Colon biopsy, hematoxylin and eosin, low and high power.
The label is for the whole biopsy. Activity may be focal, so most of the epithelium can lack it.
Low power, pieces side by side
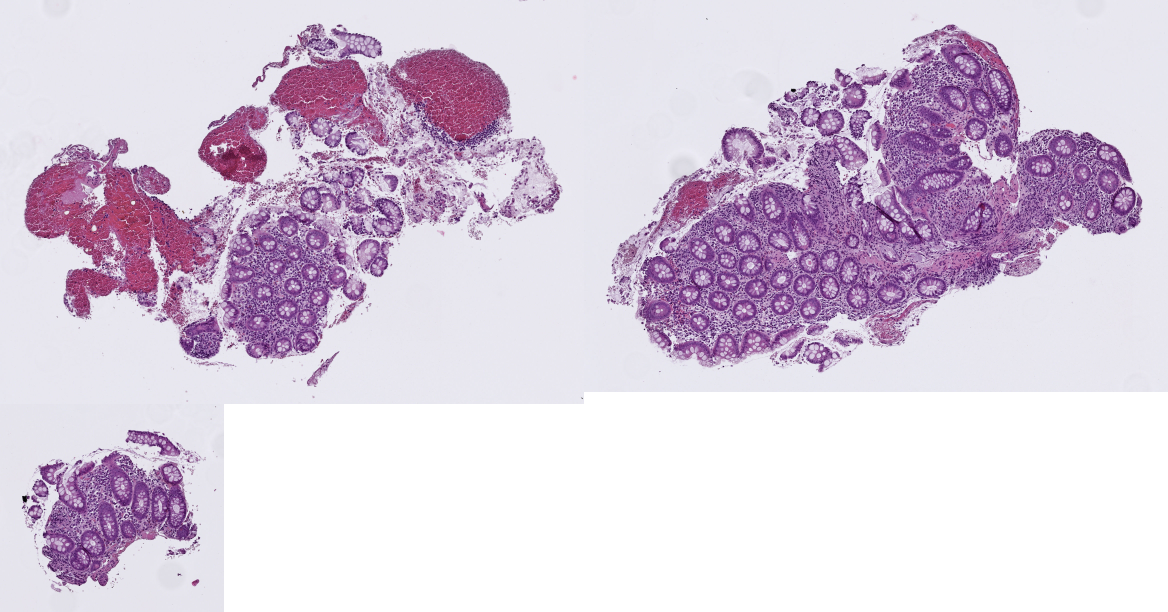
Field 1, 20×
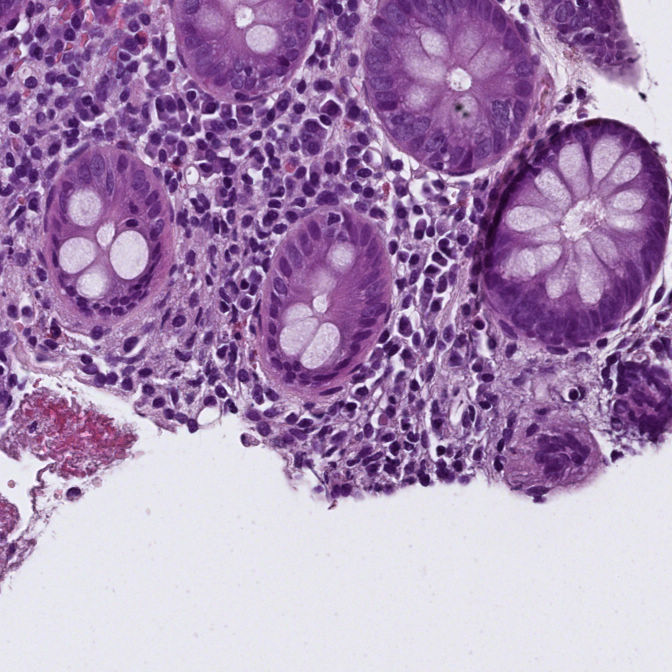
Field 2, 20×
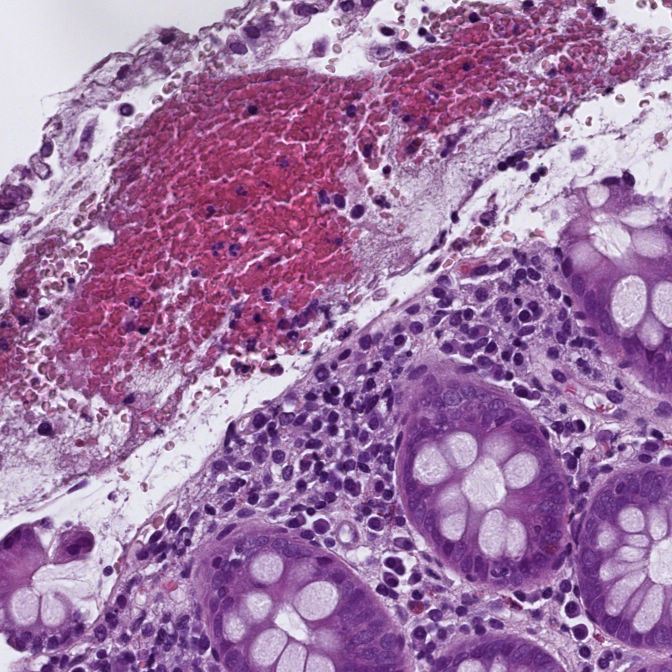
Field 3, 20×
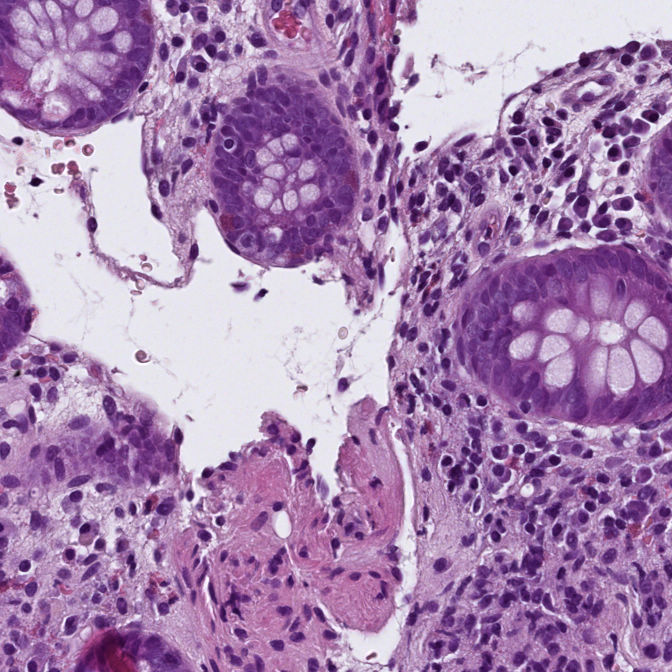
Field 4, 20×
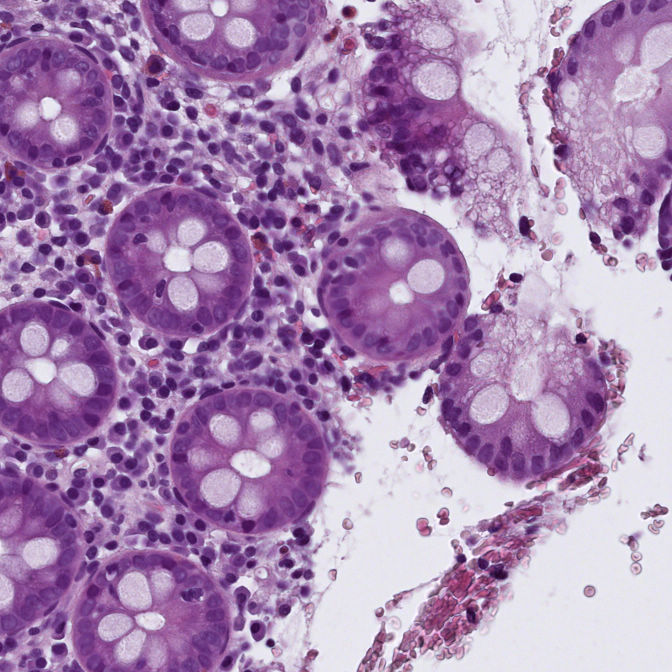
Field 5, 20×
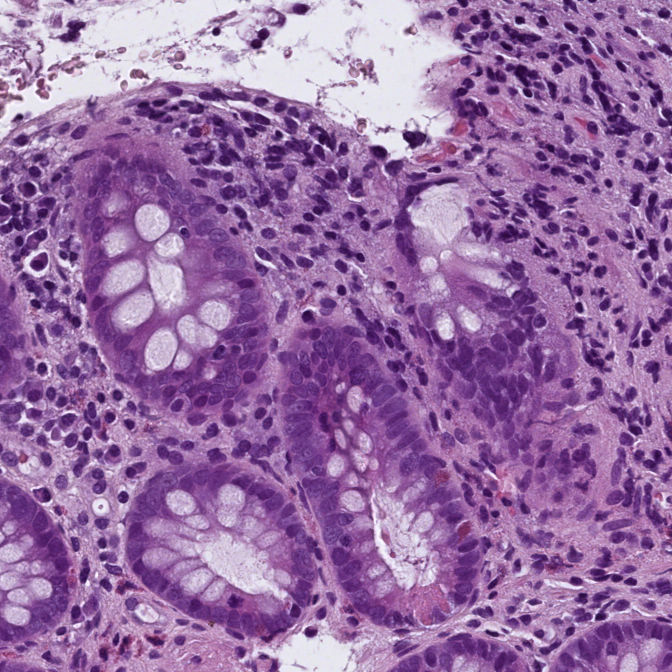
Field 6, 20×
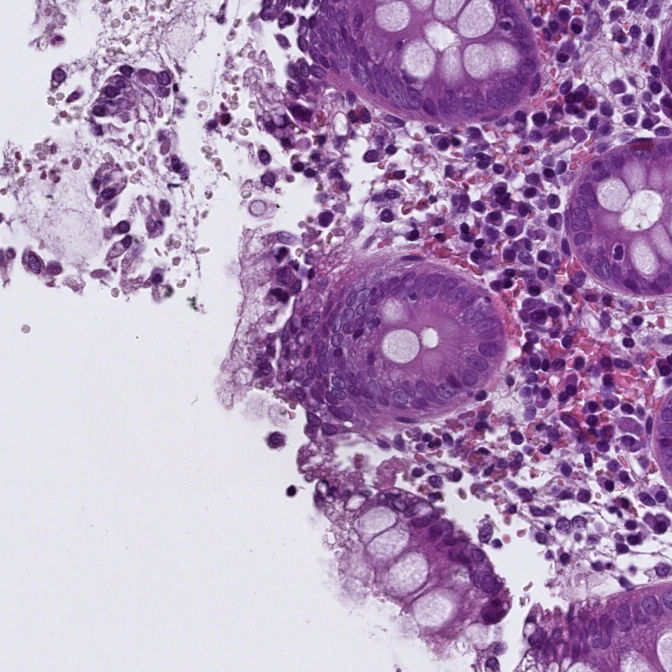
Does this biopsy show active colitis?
Colonic mucosa without active inflammation.